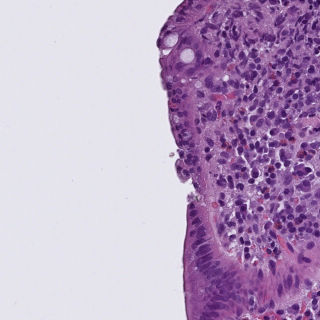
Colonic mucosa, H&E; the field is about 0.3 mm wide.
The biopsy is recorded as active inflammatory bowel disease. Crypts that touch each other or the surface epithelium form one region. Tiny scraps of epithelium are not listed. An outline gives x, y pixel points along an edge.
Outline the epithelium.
184,0 160,28 155,45 178,148 175,169 194,189 188,196 182,252 187,319 231,319 270,310 298,295 319,267 319,246 289,248 256,268 241,265 220,248 196,118 198,83 209,62 197,27 236,0
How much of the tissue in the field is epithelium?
About 35%.